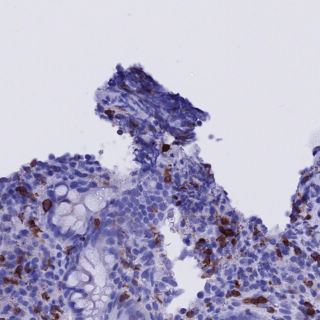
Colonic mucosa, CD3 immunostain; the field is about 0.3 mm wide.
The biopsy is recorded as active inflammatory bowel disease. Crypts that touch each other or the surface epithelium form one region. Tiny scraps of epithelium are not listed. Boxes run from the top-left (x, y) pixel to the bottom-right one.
Epithelium:
(43, 173) to (166, 319)
Epithelium makes up about 20% of the tissue, in 1 region, 1 cut by the border.